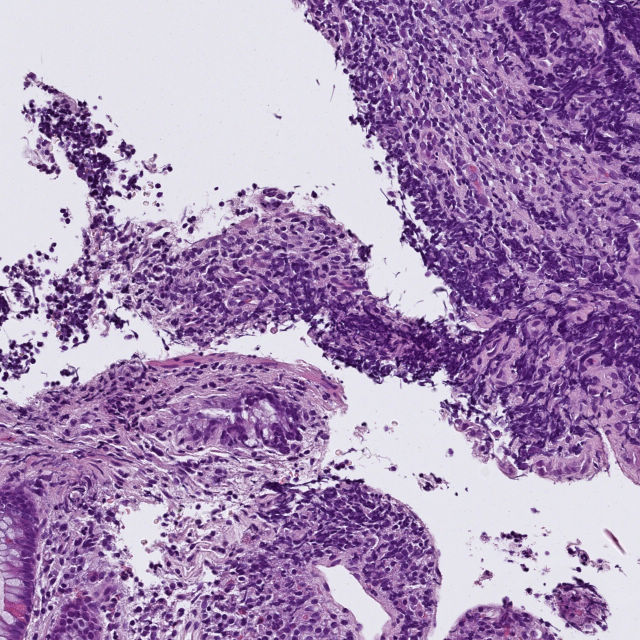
Colonic mucosa, H&E; the field is about 0.6 mm wide.
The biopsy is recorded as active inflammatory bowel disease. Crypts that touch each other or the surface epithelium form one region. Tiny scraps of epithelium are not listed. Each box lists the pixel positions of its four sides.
Epithelium:
left=0, top=485, right=40, bottom=639
left=173, top=389, right=310, bottom=453
left=43, top=594, right=103, bottom=639
Epithelium makes up under 5% of the tissue, in 3 regions, 2 cut by the border.